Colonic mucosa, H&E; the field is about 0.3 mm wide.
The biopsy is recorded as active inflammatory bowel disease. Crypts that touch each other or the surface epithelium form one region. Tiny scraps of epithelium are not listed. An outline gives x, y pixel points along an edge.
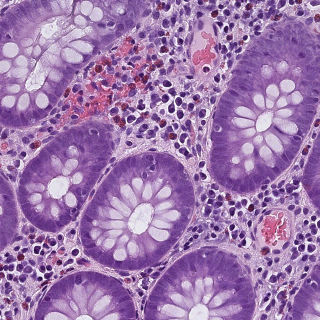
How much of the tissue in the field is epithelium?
About 55%.
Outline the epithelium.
150,0 26,0 0,20 0,123 23,129 45,118 76,75 136,25
105,122 90,120 65,130 24,169 19,203 38,228 57,232 80,212 113,152 114,139
299,21 274,24 250,44 213,114 209,170 228,191 246,195 275,180 310,130 319,36
0,174 0,252 12,242 19,223 13,190
165,152 122,160 89,204 80,236 86,253 119,271 152,266 182,235 195,208 194,186 182,164; excluding 150,205 153,212 146,230 140,234 134,233 128,225 131,215 140,205
257,298 249,275 233,255 203,248 165,273 147,301 144,319 190,319 198,305 206,308 206,319 252,319
319,133 318,137 314,143 312,152 309,156 307,165 304,169 302,177 302,183 307,196 314,207 319,210
34,317 137,319 130,293 119,281 95,271 82,271 57,282 39,302
319,263 303,283 285,319 319,319